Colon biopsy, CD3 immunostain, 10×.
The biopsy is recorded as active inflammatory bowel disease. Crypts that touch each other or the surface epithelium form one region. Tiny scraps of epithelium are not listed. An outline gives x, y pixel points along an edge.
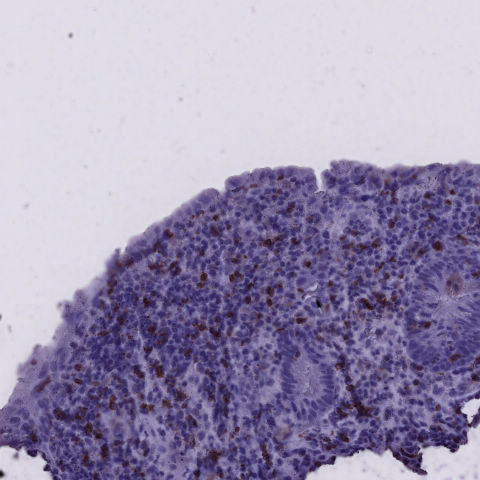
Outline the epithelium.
317,176 307,167 298,165 284,165 278,168 257,168 239,176 230,176 221,191 215,188 204,190 183,204 169,217 151,226 143,234 134,239 124,256 114,254 107,261 104,274 108,278 114,277 126,269 138,257 149,253 162,240 169,239 175,232 184,229 198,214 209,209 226,206 229,195 239,187 257,181 279,182 287,178 298,178 305,182 306,191 313,194 318,190
479,163 474,163 465,159 462,159 455,163 433,162 426,165 419,164 406,165 402,163 397,163 387,167 385,169 385,172 391,177 461,176 468,179 479,176
465,242 442,250 409,287 407,351 435,372 464,366 479,351 479,258
87,292 78,290 64,302 64,322 56,333 55,343 37,346 18,367 14,389 0,411 1,447 18,450 33,436 39,401 52,379 64,368 72,343 80,335 87,318
290,327 277,340 280,365 275,410 297,424 311,427 335,404 339,383 315,331 308,326
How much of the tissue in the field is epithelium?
About 20%.